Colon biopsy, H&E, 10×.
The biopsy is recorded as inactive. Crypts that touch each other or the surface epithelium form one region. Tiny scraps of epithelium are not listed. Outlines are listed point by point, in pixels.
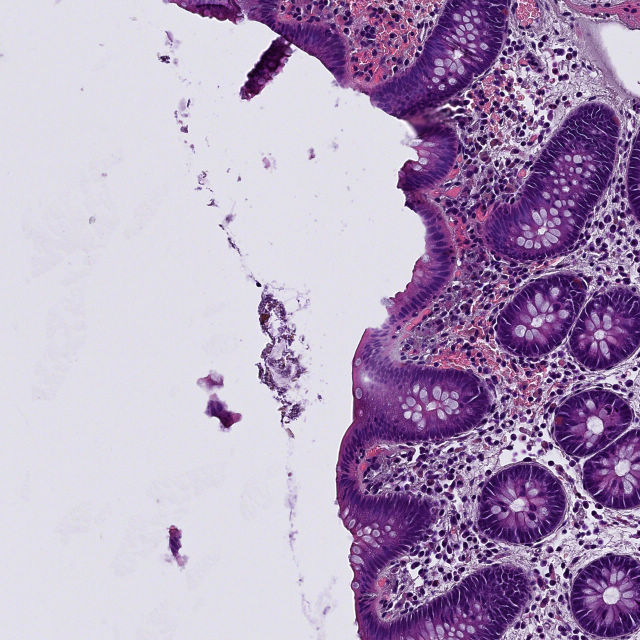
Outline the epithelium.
163,0 190,12 222,21 228,20 236,25 245,18 259,22 276,35 248,75 248,80 240,91 244,99 258,94 282,69 295,50 303,51 317,59 341,87 351,84 351,60 345,38 327,24 297,22 280,16 282,0
511,0 448,0 415,63 368,91 376,107 405,120 415,133 417,157 404,165 398,182 407,207 424,228 424,252 406,288 389,301 385,320 365,331 352,361 352,423 338,454 336,503 352,536 348,560 359,639 501,639 533,594 521,568 494,564 400,617 384,618 379,612 383,572 412,551 435,518 426,499 396,492 373,495 362,485 364,459 375,447 442,442 475,428 491,406 486,387 473,373 401,362 395,346 398,332 450,283 457,262 433,192 453,171 460,142 445,123 422,117 492,66 507,34
610,106 584,104 567,117 542,149 518,197 486,219 484,239 493,252 519,262 539,262 573,247 603,197 618,158 621,125
639,130 632,144 632,150 628,161 628,172 626,175 626,187 630,208 639,222
497,323 503,347 520,357 550,353 573,327 569,341 573,356 591,370 605,371 639,348 639,293 621,286 602,289 583,308 588,292 585,283 571,273 558,273 525,287
208,404 208,413 212,416 218,417 224,427 227,428 240,416 238,414 233,414 226,411 223,405 217,401 211,400
536,463 508,466 484,484 478,498 477,522 487,537 527,546 552,534 561,523 567,508 566,493 560,481
571,396 555,415 557,444 572,456 589,458 583,484 600,505 639,508 639,428 631,427 630,406 602,388
609,553 579,573 571,589 570,610 590,634 615,639 639,629 639,561 627,554
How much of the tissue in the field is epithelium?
About 50%.